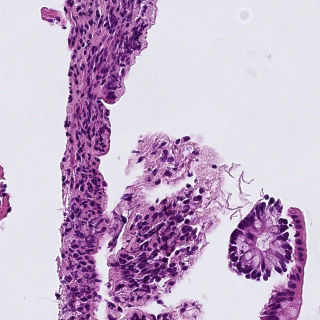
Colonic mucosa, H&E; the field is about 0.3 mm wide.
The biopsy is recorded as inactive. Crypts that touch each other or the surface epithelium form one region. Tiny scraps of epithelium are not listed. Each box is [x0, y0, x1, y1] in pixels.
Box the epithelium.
[228, 201, 308, 319]
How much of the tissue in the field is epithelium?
About 15%.